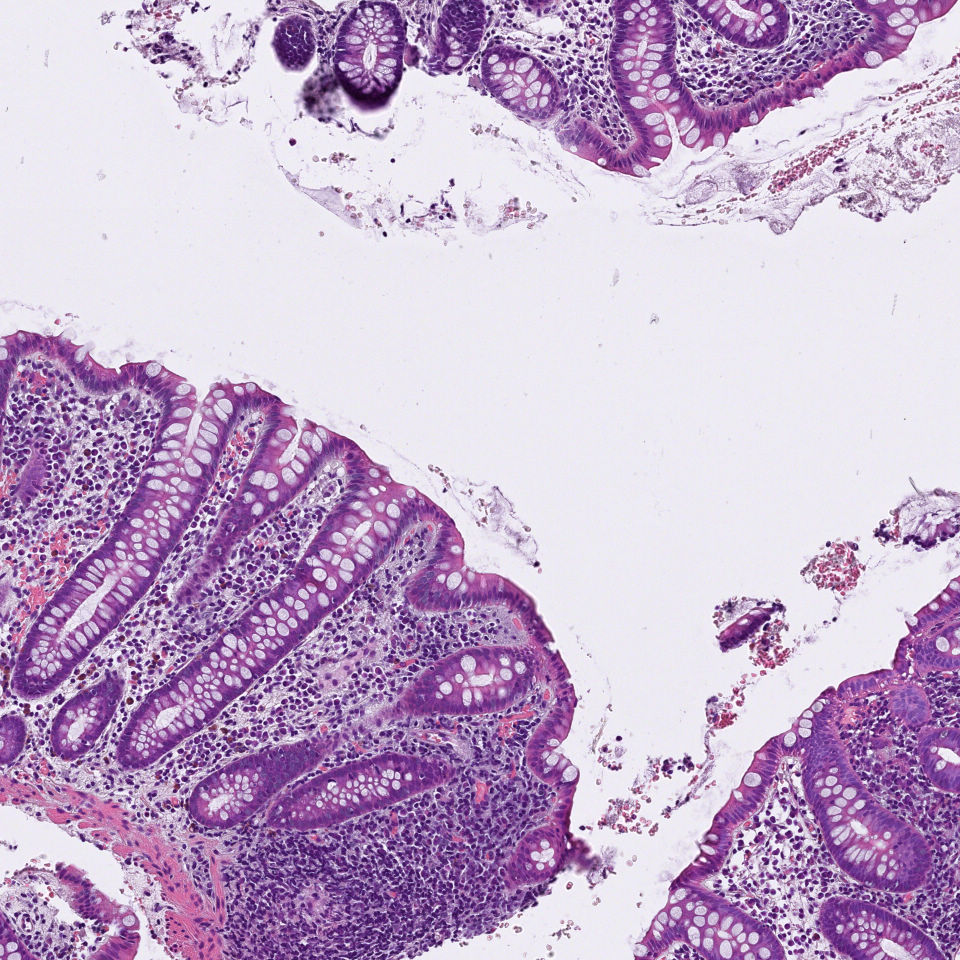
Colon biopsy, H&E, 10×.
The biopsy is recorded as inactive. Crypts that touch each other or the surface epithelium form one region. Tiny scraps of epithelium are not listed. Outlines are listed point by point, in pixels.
Epithelium:
(292, 16) (276, 28) (272, 44) (282, 65) (297, 72) (312, 59) (316, 40) (310, 23) (299, 16)
(382, 0) (364, 1) (340, 27) (333, 57) (339, 84) (353, 103) (368, 111) (385, 106) (395, 94) (408, 47) (404, 17) (395, 5)
(481, 0) (447, 2) (438, 20) (436, 37) (430, 48) (429, 64) (432, 69) (442, 74) (459, 71) (471, 60) (484, 34) (487, 21) (486, 9)
(484, 52) (481, 80) (502, 106) (521, 118) (536, 122) (557, 115) (562, 107) (561, 86) (537, 58) (510, 46) (497, 46)
(557, 140) (564, 150) (604, 170) (643, 177) (671, 152) (667, 114) (673, 118) (684, 146) (700, 150) (725, 146) (734, 133) (756, 126) (769, 112) (814, 98) (836, 75) (875, 69) (898, 58) (920, 24) (944, 16) (958, 0) (851, 0) (873, 18) (874, 26) (847, 55) (744, 105) (716, 110) (701, 107) (679, 75) (678, 28) (669, 1) (615, 0) (609, 69) (635, 141) (621, 150) (581, 119) (564, 119) (555, 128)
(683, 0) (720, 35) (743, 47) (770, 49) (788, 33) (790, 18) (778, 0)
(0, 337) (0, 495) (7, 401) (25, 357) (59, 361) (92, 394) (135, 389) (161, 409) (146, 472) (103, 545) (55, 593) (26, 637) (12, 680) (20, 696) (36, 700) (56, 690) (147, 593) (214, 482) (233, 430) (256, 416) (262, 425) (258, 447) (203, 558) (176, 596) (179, 604) (193, 601) (233, 548) (325, 467) (344, 471) (345, 489) (289, 576) (131, 715) (117, 744) (119, 764) (132, 772) (145, 769) (213, 721) (342, 604) (407, 533) (422, 527) (433, 541) (406, 589) (412, 604) (430, 613) (501, 608) (527, 643) (462, 650) (427, 670) (381, 716) (395, 721) (489, 714) (545, 684) (553, 704) (528, 746) (528, 761) (555, 787) (558, 801) (550, 822) (519, 844) (506, 872) (513, 883) (527, 885) (568, 865) (587, 869) (598, 863) (570, 830) (580, 772) (559, 751) (578, 704) (570, 672) (550, 648) (553, 636) (533, 599) (508, 579) (466, 564) (465, 541) (443, 508) (397, 482) (347, 436) (309, 420) (299, 426) (287, 404) (252, 381) (219, 383) (199, 401) (193, 386) (155, 360) (108, 367) (61, 334) (21, 330); excluding (111, 579) (113, 583) (110, 589) (96, 606) (90, 618) (82, 622) (73, 630) (64, 634) (63, 630) (66, 623) (74, 615) (79, 607) (104, 584) (107, 578)
(41, 457) (36, 457) (31, 461) (20, 483) (20, 496) (25, 502) (37, 497) (43, 487) (48, 467)
(959, 575) (906, 624) (908, 633) (890, 668) (830, 686) (788, 730) (754, 754) (698, 844) (697, 856) (671, 884) (665, 906) (636, 945) (633, 959) (659, 959) (676, 944) (688, 945) (705, 959) (786, 959) (769, 927) (714, 895) (706, 882) (723, 865) (739, 828) (766, 802) (787, 759) (799, 762) (805, 797) (828, 849) (849, 876) (901, 894) (924, 883) (933, 864) (928, 844) (866, 790) (848, 764) (838, 716) (854, 700) (886, 694) (894, 714) (910, 728) (925, 724) (928, 703) (907, 681) (907, 673) (959, 670) (959, 621) (934, 629) (959, 612)
(771, 611) (757, 607) (740, 617) (720, 636) (721, 650) (726, 652) (747, 642) (770, 618)
(959, 525) (952, 519) (945, 519) (935, 524) (924, 522) (910, 539) (915, 545) (928, 550) (953, 538) (959, 532)
(18, 716) (4, 716) (0, 719) (0, 765) (13, 762) (23, 751) (27, 727)
(119, 678) (107, 676) (68, 701) (58, 712) (50, 734) (56, 756) (69, 762) (94, 747) (123, 695) (124, 685)
(339, 740) (323, 731) (246, 756) (201, 781) (189, 798) (187, 809) (209, 829) (232, 828) (257, 812) (288, 783) (313, 769) (338, 746)
(454, 769) (438, 757) (427, 759) (399, 753) (350, 762) (285, 795) (267, 819) (279, 829) (329, 827) (440, 785) (454, 774)
(931, 729) (920, 737) (918, 744) (922, 768) (934, 785) (959, 794) (959, 763) (946, 760) (939, 753) (943, 748) (959, 757) (959, 730)
(59, 862) (54, 873) (65, 888) (72, 909) (84, 919) (104, 929) (116, 928) (107, 941) (88, 959) (134, 959) (141, 940) (140, 921) (135, 910) (104, 894) (82, 870) (71, 864)
(0, 907) (0, 959) (38, 959) (16, 937)
(820, 911) (823, 934) (850, 959) (946, 959) (919, 929) (871, 903) (832, 898)
Epithelium makes up about 40% of the tissue, in 19 regions, 12 cut by the border.